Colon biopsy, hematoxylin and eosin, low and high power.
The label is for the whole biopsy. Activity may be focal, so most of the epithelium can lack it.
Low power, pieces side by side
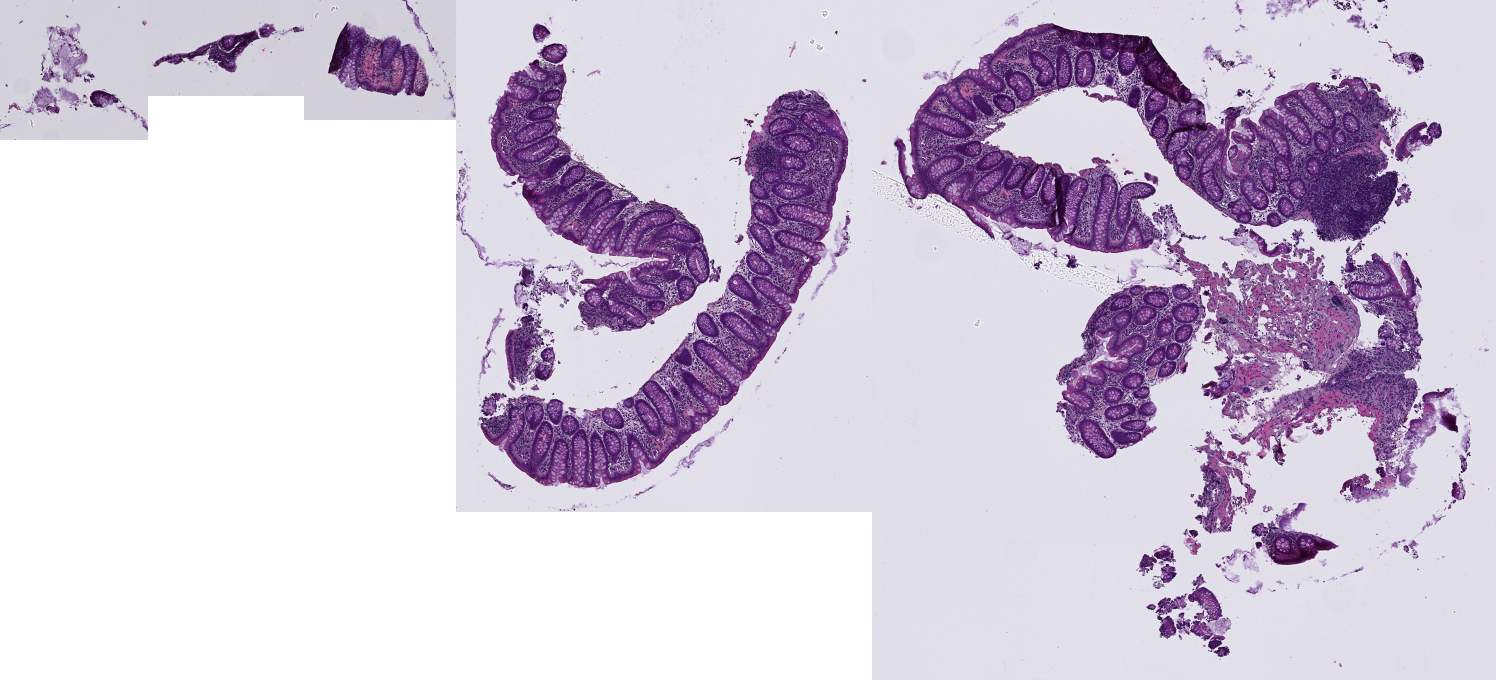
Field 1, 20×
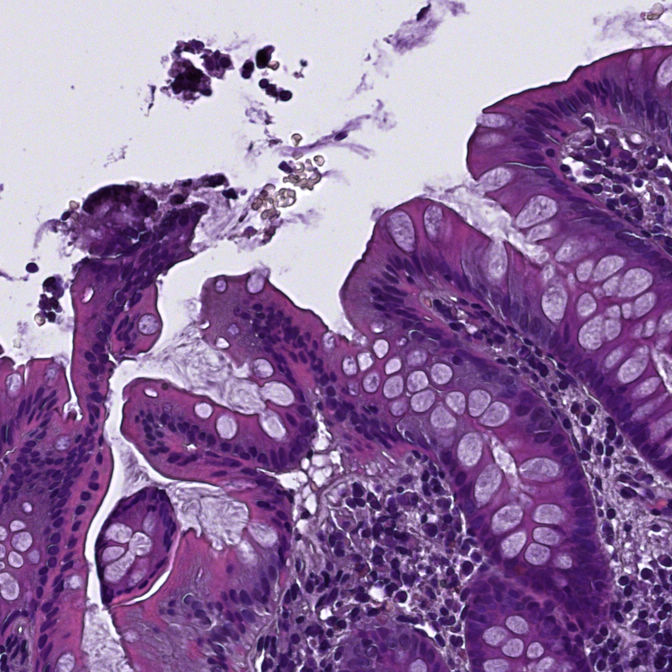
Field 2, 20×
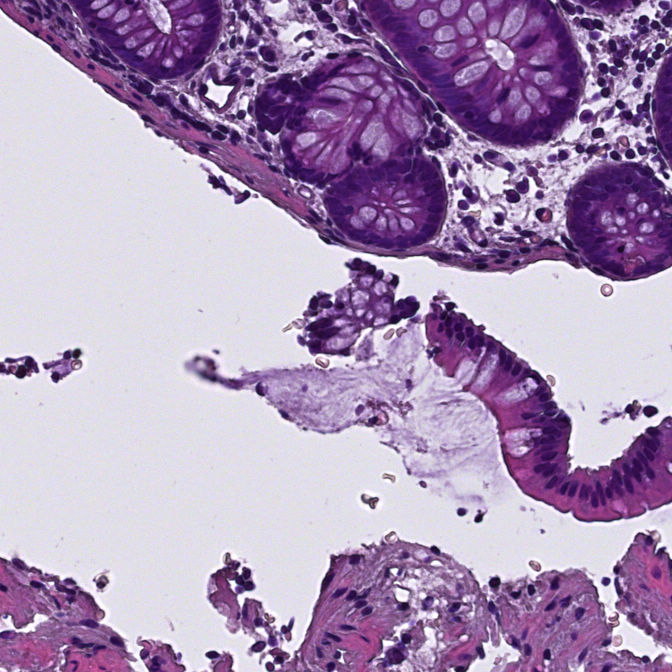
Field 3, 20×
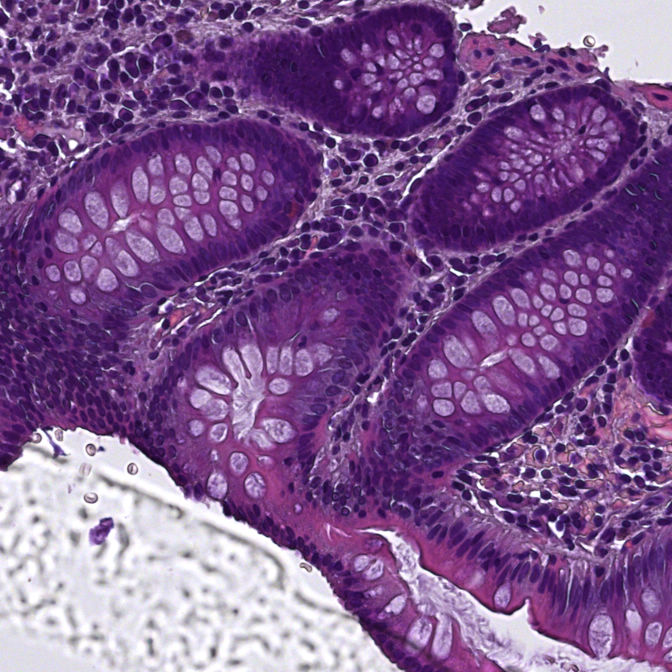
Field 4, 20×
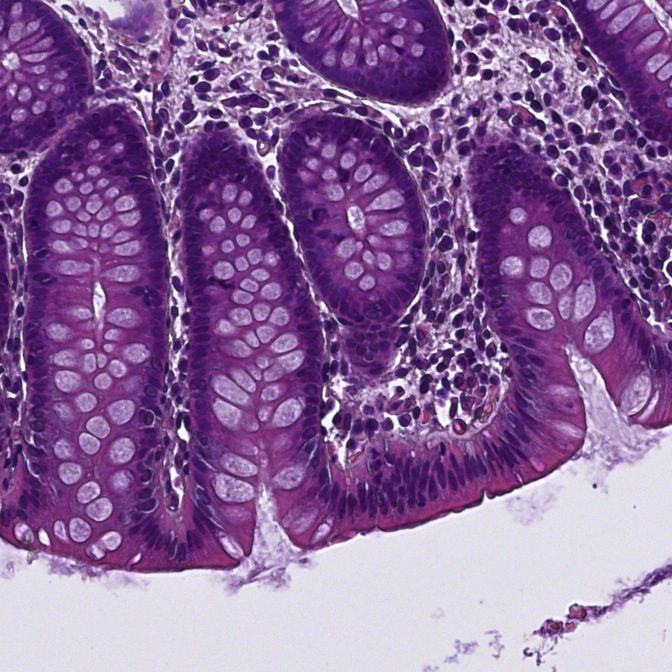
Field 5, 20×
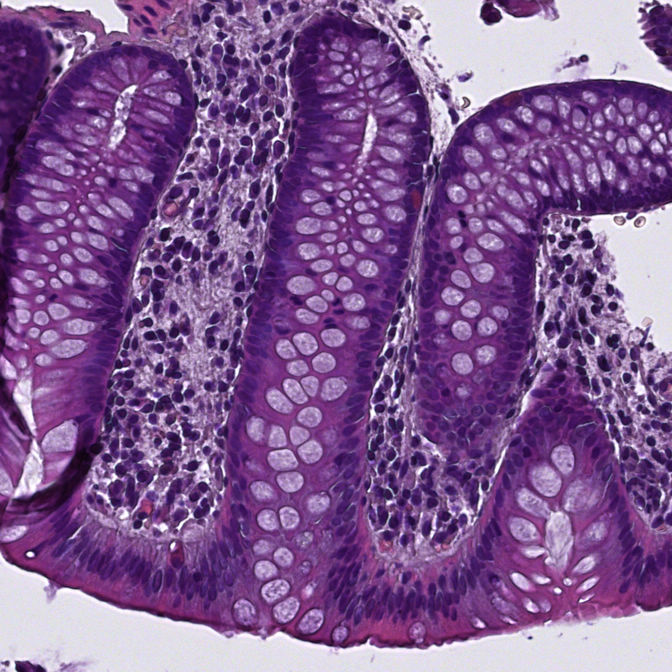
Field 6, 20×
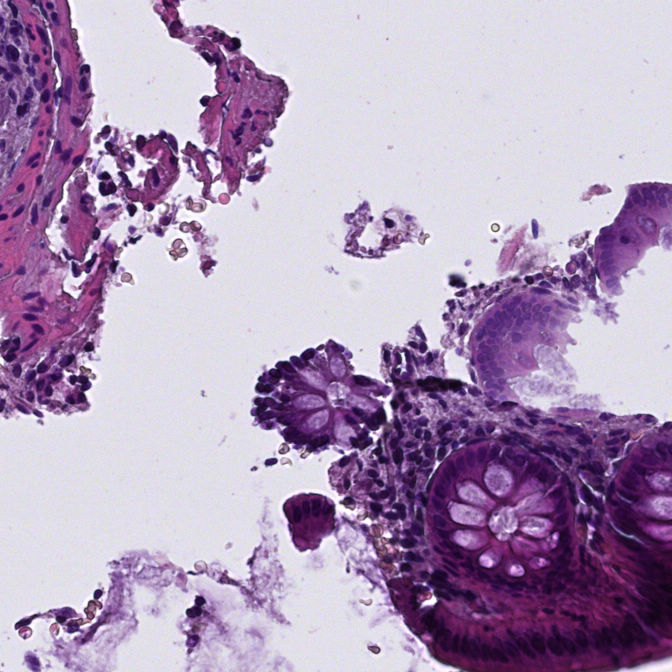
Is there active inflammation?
Inactive: the epithelium is free of neutrophils.